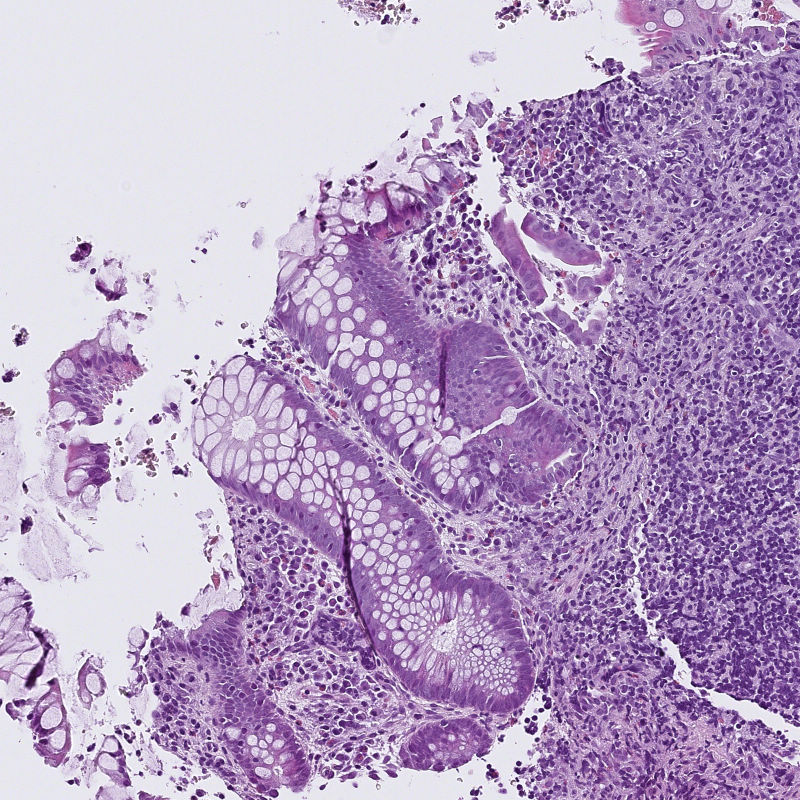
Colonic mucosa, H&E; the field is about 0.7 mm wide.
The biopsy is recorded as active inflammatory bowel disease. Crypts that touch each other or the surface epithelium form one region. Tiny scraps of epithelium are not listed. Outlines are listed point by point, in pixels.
Epithelium:
489,98 467,104 455,130 462,140 433,148 430,139 439,137 443,121 430,121 422,152 407,171 420,176 420,189 387,183 361,193 345,186 331,195 333,182 321,179 316,252 278,252 277,323 328,372 371,434 438,498 464,512 481,506 493,490 522,505 539,501 576,474 586,450 566,418 532,389 497,330 472,320 444,327 428,318 389,248 390,238 459,188 463,178 450,157 479,146 474,130 494,114
619,0 624,22 646,34 648,78 698,61 722,44 760,44 769,53 787,41 780,26 738,28 725,15 731,0
492,218 489,232 495,245 523,284 527,296 534,305 541,305 548,294 542,275 527,250 521,233 568,265 593,266 594,273 591,276 575,277 566,281 567,289 575,299 580,301 592,300 598,297 612,281 614,268 598,252 538,218 527,215 519,226 512,220 506,220 506,215 503,212 499,212
110,325 66,351 51,368 48,413 55,420 61,404 71,408 71,413 58,423 66,432 76,424 99,424 113,393 132,386 144,373 131,343 127,342 121,349 113,344 114,328
247,356 250,386 263,386 251,415 264,432 246,443 198,443 213,481 290,524 336,564 363,635 414,695 495,715 520,707 535,671 508,593 454,571 425,513 281,372; excluding 456,619 457,636 453,640 452,648 447,652 438,651 433,646 437,631 441,626 447,625 452,620
545,310 545,314 548,319 574,344 580,347 588,347 593,345 598,340 604,329 603,324 596,319 590,320 587,327 584,329 579,321 572,318 558,306 553,306
105,444 84,439 69,445 64,480 73,486 68,491 71,497 80,498 89,488 100,488 109,481 110,456
0,579 0,657 16,657 0,666 0,680 9,683 17,677 31,690 47,667 58,663 59,645 48,629 32,623 35,610 30,592 13,576
127,638 126,657 134,658 130,669 137,676 118,688 121,695 135,699 143,693 149,661 190,660 210,685 209,701 216,708 221,740 256,789 274,797 282,786 294,793 305,787 311,775 306,755 280,709 245,662 248,601 216,610 189,631 159,611 153,627 159,631 157,636 151,637 143,628 136,641
53,677 47,682 47,691 40,697 15,698 4,708 11,719 27,724 35,741 35,750 49,761 60,764 71,747 72,727 63,703 65,694 61,690 59,679
87,661 80,669 77,676 76,695 82,706 85,709 90,710 93,705 93,701 105,693 107,684 101,672 101,668 99,666 94,666
105,735 93,761 95,770 108,776 113,784 101,785 94,799 134,799 127,790 133,786 123,746 116,736
492,739 471,719 444,720 426,725 401,747 399,757 408,769 441,772 467,764 474,756 481,758
Epithelium makes up about 30% of the tissue, in 13 regions, 3 cut by the border.